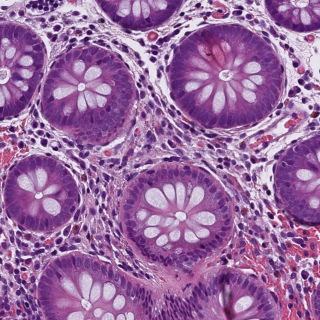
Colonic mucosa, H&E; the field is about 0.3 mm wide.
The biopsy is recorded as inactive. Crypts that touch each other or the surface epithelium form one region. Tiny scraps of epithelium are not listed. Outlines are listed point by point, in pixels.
Epithelium makes up about 55% of the tissue, in 8 regions, 5 cut by the border.
Epithelium:
5,23 0,25 0,118 11,118 33,99 47,51 34,31
78,47 53,65 40,110 50,124 80,141 97,145 115,140 129,121 134,81 114,53 97,46
95,0 114,23 122,28 135,31 152,30 164,25 180,9 184,1
200,29 173,56 169,85 174,101 193,120 211,129 245,129 258,124 273,111 283,92 285,70 279,56 263,38 242,25 214,24
264,0 267,12 278,25 301,34 319,30 319,0
32,155 9,173 4,186 4,203 7,213 19,225 46,234 63,226 72,217 80,191 60,161 45,155
38,285 47,319 280,319 256,276 235,265 203,271 230,239 234,206 212,175 190,165 145,171 121,202 128,239 167,282 148,285 77,252 51,262
294,145 279,160 274,187 293,219 319,229 319,137